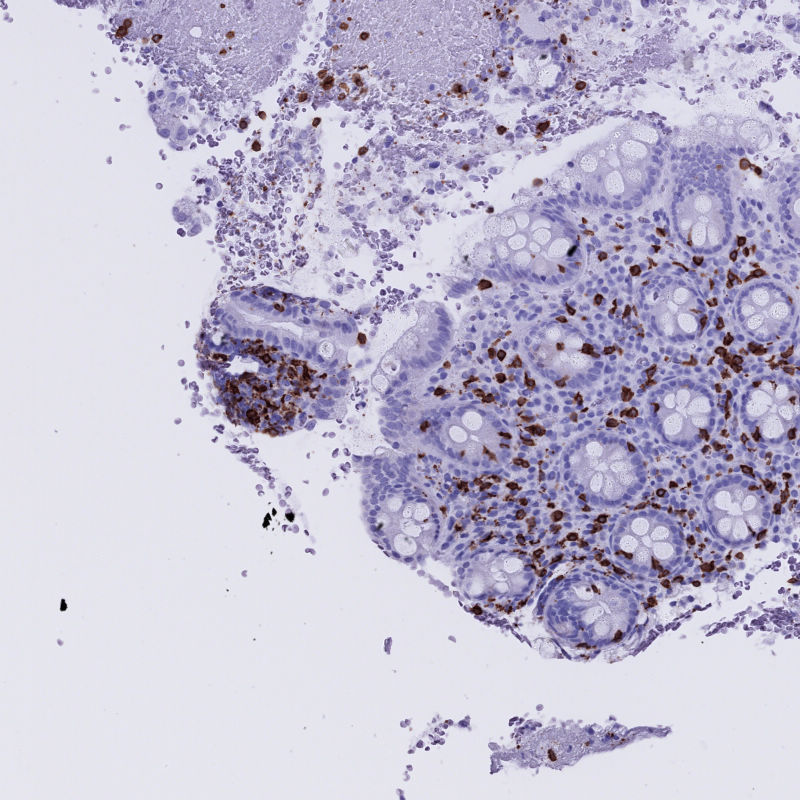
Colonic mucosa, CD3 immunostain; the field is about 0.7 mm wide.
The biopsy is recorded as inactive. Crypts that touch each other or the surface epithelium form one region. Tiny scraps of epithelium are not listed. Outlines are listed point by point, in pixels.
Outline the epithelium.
(777, 130) (732, 114) (709, 113) (691, 127) (670, 124) (657, 111) (629, 114) (566, 161) (540, 193) (500, 213) (497, 233) (464, 255) (442, 288) (461, 300) (493, 285) (546, 292) (574, 285) (586, 267) (578, 219) (637, 212) (664, 176) (678, 242) (697, 256) (721, 254) (735, 235) (740, 190)
(530, 38) (518, 48) (516, 57) (525, 63) (525, 72) (521, 75) (516, 68) (513, 78) (515, 88) (524, 101) (543, 103) (552, 99) (567, 84) (569, 71) (563, 52) (557, 44) (547, 38)
(797, 152) (788, 159) (782, 159) (772, 170) (756, 171) (754, 174) (764, 182) (767, 197) (775, 205) (783, 235) (799, 250) (799, 153)
(210, 305) (208, 317) (227, 340) (252, 340) (319, 370) (320, 385) (310, 404) (313, 420) (334, 421) (348, 411) (355, 381) (350, 352) (370, 347) (361, 330) (371, 315) (369, 308) (325, 311) (299, 304) (270, 285) (236, 290)
(420, 300) (413, 305) (415, 323) (385, 352) (373, 373) (381, 380) (371, 388) (380, 402) (378, 426) (385, 445) (353, 459) (360, 475) (361, 518) (370, 537) (400, 564) (419, 568) (429, 558) (449, 568) (467, 600) (520, 603) (536, 585) (535, 561) (520, 548) (497, 545) (453, 553) (440, 508) (420, 481) (423, 448) (470, 470) (498, 469) (514, 454) (512, 433) (493, 410) (474, 402) (423, 399) (423, 381) (444, 361) (454, 342) (455, 319) (444, 303)
(525, 330) (522, 349) (542, 380) (563, 391) (583, 391) (603, 377) (605, 358) (600, 347) (568, 317) (541, 320)
(633, 285) (631, 304) (655, 335) (673, 344) (700, 337) (707, 326) (707, 309) (692, 284) (672, 274) (655, 273)
(670, 378) (649, 394) (647, 419) (667, 447) (689, 452) (713, 435) (718, 423) (718, 402) (704, 384) (692, 378)
(758, 280) (737, 294) (734, 313) (736, 323) (745, 335) (761, 345) (771, 345) (787, 338) (797, 326) (799, 307) (793, 294) (782, 284)
(770, 372) (757, 376) (748, 384) (737, 410) (744, 429) (753, 441) (778, 448) (793, 441) (799, 433) (799, 383) (789, 376)
(580, 435) (562, 455) (562, 478) (575, 497) (604, 510) (633, 502) (649, 480) (648, 463) (638, 447) (607, 431)
(633, 511) (620, 521) (612, 534) (614, 556) (641, 578) (660, 579) (672, 575) (684, 562) (686, 536) (671, 514) (657, 508)
(730, 474) (707, 489) (702, 509) (709, 534) (729, 549) (741, 549) (768, 534) (774, 522) (774, 506) (759, 483)
(547, 585) (540, 597) (543, 628) (568, 648) (618, 647) (639, 629) (642, 609) (633, 591) (598, 568) (560, 575)
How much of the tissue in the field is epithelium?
About 30%.